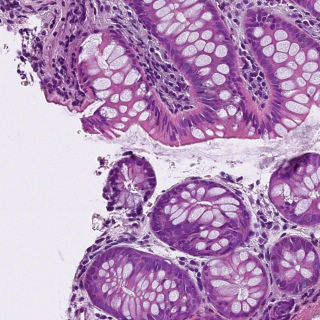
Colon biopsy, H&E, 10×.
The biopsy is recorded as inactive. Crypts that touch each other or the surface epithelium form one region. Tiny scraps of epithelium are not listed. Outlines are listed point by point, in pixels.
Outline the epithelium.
(70, 55) (86, 98) (97, 105) (82, 126) (107, 141) (133, 127) (173, 148) (215, 139) (273, 141) (296, 134) (312, 106) (319, 109) (319, 43) (267, 8) (250, 10) (243, 21) (246, 41) (270, 84) (263, 108) (246, 91) (234, 40) (211, 0) (122, 0) (188, 80) (193, 106) (183, 113) (170, 113) (117, 28) (92, 27)
(242, 197) (198, 177) (166, 191) (151, 211) (150, 227) (160, 240) (200, 260) (200, 282) (162, 257) (111, 247) (96, 256) (85, 276) (93, 304) (117, 319) (256, 316) (267, 302) (269, 277) (252, 252) (252, 215)
(132, 154) (114, 165) (103, 195) (110, 209) (134, 219) (141, 215) (157, 186) (157, 178) (152, 165) (145, 158)
(318, 153) (286, 157) (268, 183) (272, 205) (291, 222) (309, 228) (319, 225)
(319, 240) (316, 242) (293, 235) (273, 246) (269, 255) (274, 284) (281, 292) (297, 295) (319, 282)
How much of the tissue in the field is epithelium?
About 65%.